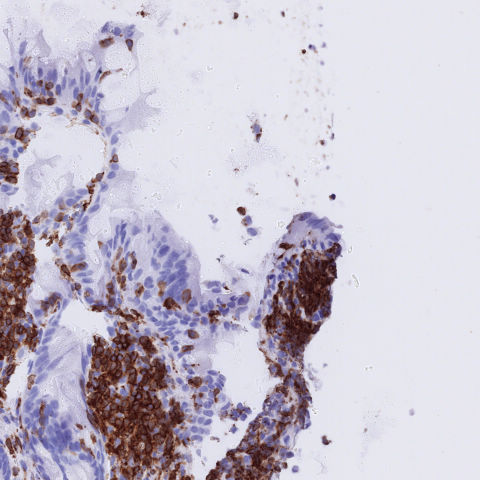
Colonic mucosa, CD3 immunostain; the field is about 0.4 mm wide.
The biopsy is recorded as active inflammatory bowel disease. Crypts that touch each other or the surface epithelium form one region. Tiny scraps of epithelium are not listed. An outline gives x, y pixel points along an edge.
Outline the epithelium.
25,22 15,39 9,29 3,31 10,58 0,62 0,138 28,98 40,105 69,106 99,130 107,147 106,166 84,187 76,187 74,174 68,172 67,185 55,200 45,192 38,198 46,181 43,167 55,167 55,157 37,156 23,174 34,234 48,237 57,224 69,220 71,212 79,212 64,241 68,294 55,290 28,299 32,314 46,328 23,394 26,443 39,479 108,479 106,465 81,434 90,353 60,323 72,299 80,296 95,313 114,312 127,301 160,335 181,371 195,378 213,370 211,359 198,354 212,351 227,334 241,331 239,320 248,298 224,293 216,281 204,281 193,248 159,210 144,212 143,204 134,201 137,174 121,165 118,148 129,132 143,130 146,119 159,114 159,108 146,101 156,88 141,91 131,104 113,109 104,107 106,95 101,89 108,77 128,75 122,67 109,68 106,55 130,37 130,27 105,23 88,47 66,58 55,56 44,32 32,32; excluding 128,209 129,211 121,217 111,216 108,219 111,227 110,235 108,236 103,235 100,229 95,233 92,233 90,231 91,221 93,219 98,220 99,219 99,214 104,204 113,210 119,208
285,229 285,235 291,240 311,239 321,245 338,245 342,241 334,223 312,211 294,215
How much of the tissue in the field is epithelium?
About 45%.